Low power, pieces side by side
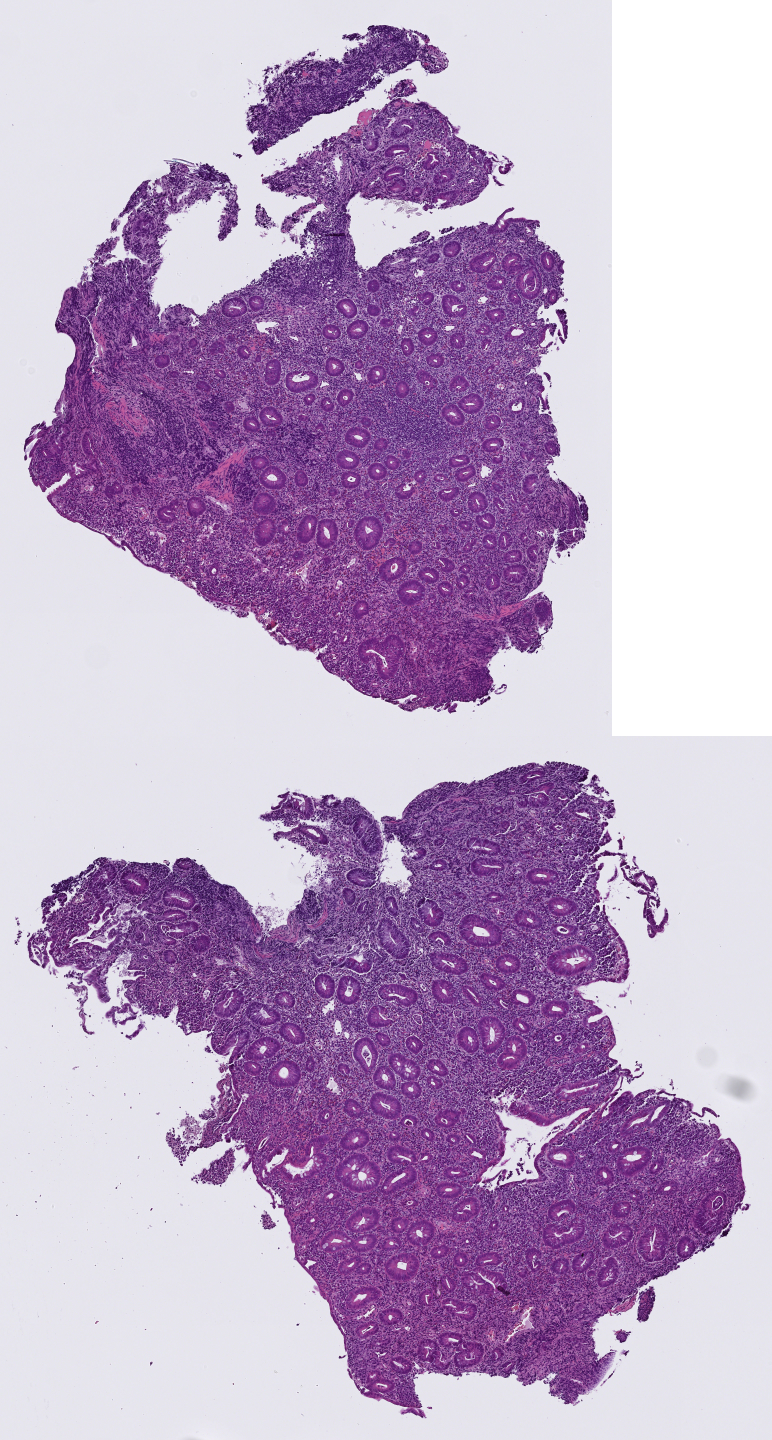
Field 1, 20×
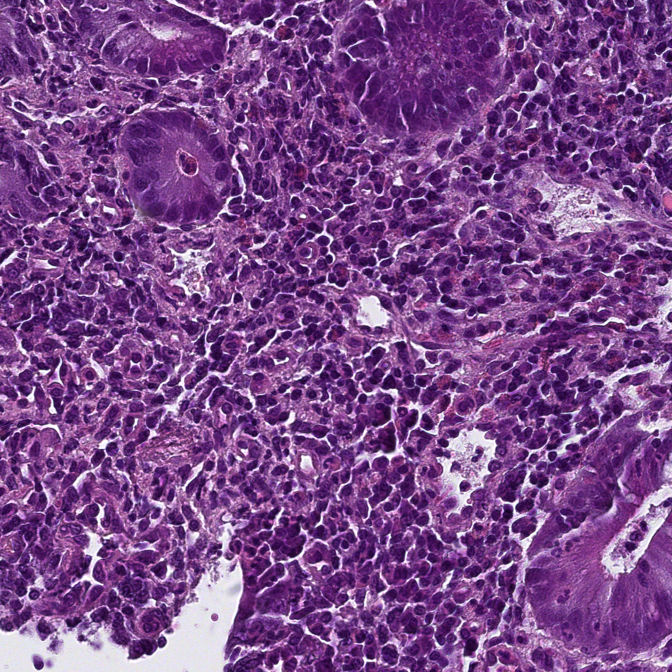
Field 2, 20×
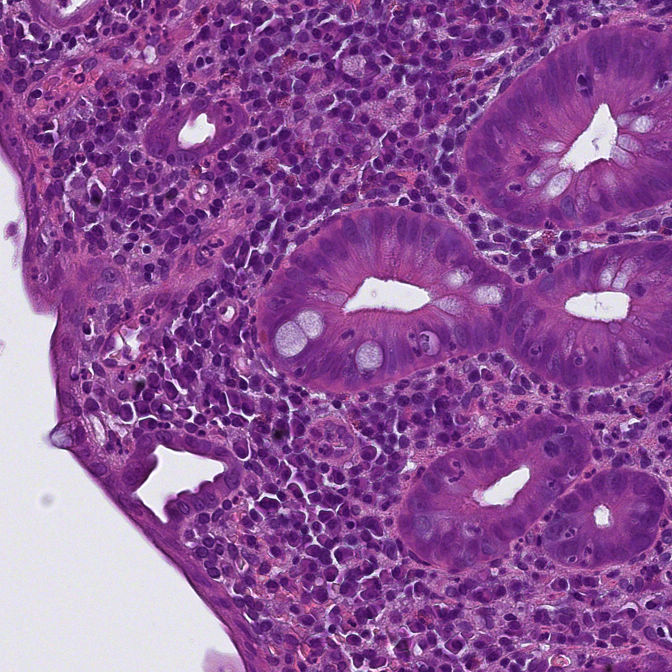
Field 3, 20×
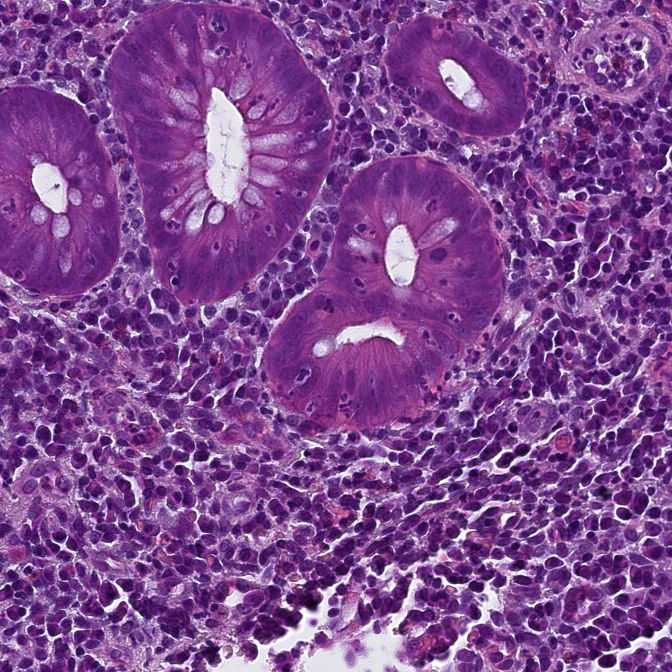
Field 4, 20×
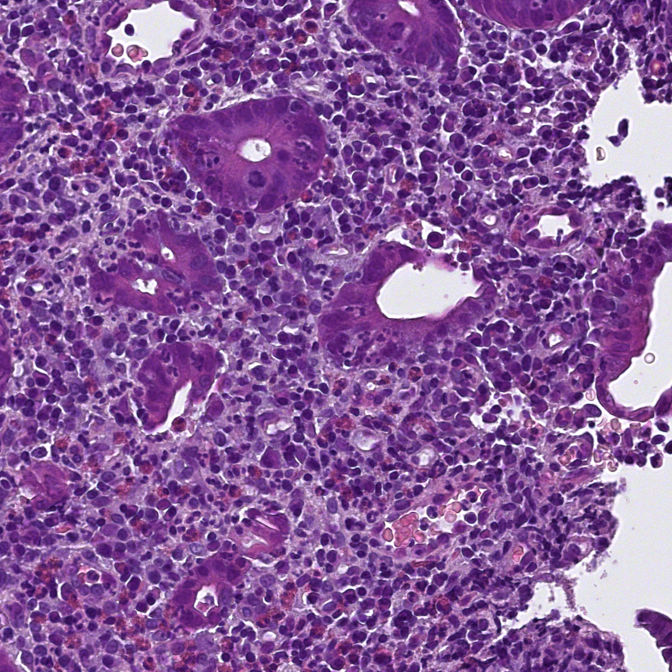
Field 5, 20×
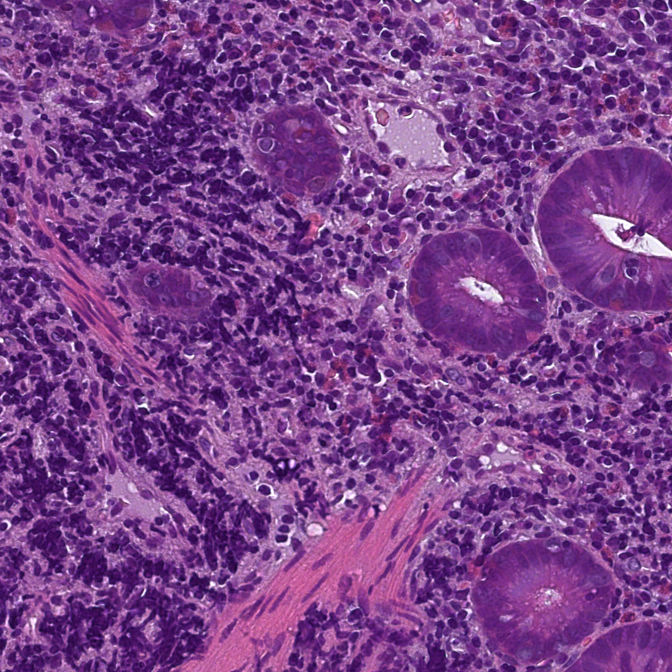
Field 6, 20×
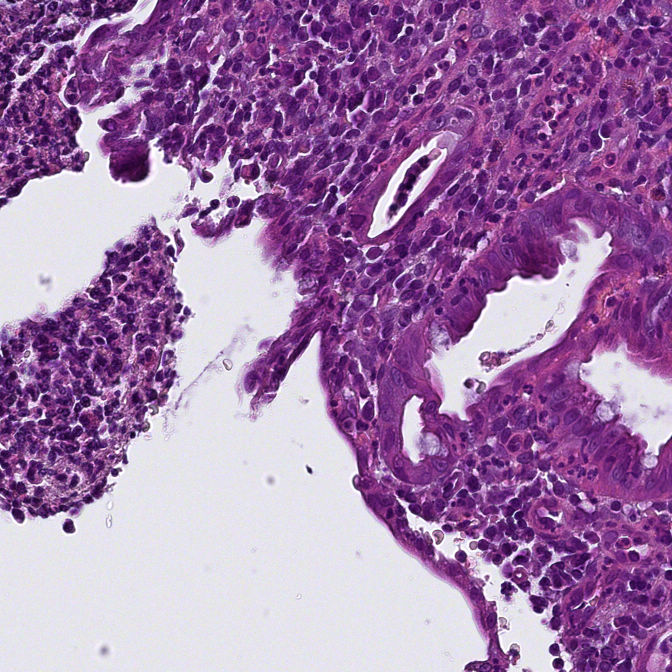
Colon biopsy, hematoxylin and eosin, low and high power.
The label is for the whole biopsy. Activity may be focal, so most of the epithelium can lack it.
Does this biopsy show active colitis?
Inflammatory bowel disease, active.